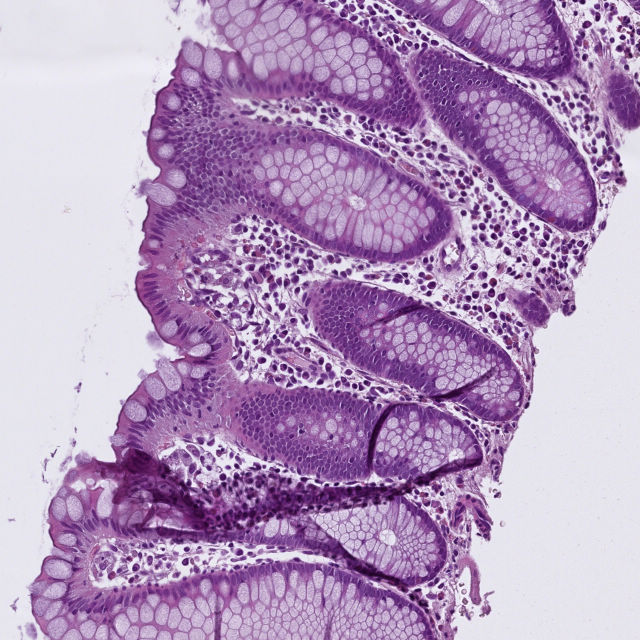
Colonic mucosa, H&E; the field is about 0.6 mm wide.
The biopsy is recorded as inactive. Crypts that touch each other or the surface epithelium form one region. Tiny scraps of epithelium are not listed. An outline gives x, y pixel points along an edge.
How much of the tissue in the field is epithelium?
About 65%.
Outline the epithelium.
201,0 226,48 186,40 156,96 146,145 158,174 143,186 135,278 156,332 177,356 123,404 115,459 81,459 48,508 52,549 30,589 31,611 48,639 437,639 417,605 327,563 272,561 133,588 93,584 90,558 107,539 311,551 400,588 432,580 447,562 438,524 390,487 296,487 206,507 177,488 158,457 173,438 224,433 270,462 332,482 379,476 425,486 484,458 472,430 446,411 407,402 380,408 346,392 239,380 226,329 188,304 178,265 188,243 247,216 375,264 425,254 454,227 432,188 324,131 245,117 237,100 318,98 409,129 429,116 517,204 567,232 594,224 595,182 549,110 492,70 429,50 410,57 407,76 377,38 312,0
388,0 501,69 548,82 579,66 554,0
614,72 603,83 604,105 623,128 638,127 639,91 628,76 621,72
309,289 317,331 357,367 433,400 459,403 499,424 520,412 527,390 519,369 466,323 359,281 317,281
515,290 511,295 514,307 530,322 536,325 545,324 550,317 545,304 535,294 527,290